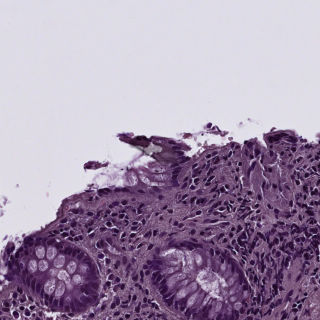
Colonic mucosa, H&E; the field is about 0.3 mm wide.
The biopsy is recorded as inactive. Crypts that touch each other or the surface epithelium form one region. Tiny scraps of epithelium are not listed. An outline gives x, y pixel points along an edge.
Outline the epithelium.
(5, 245) (1, 259) (7, 267) (9, 288) (19, 289) (51, 310) (72, 315) (84, 313) (98, 301) (99, 272) (82, 249) (45, 233) (28, 236) (17, 249) (13, 240)
(124, 135) (122, 140) (138, 148) (148, 160) (127, 169) (116, 191) (153, 206) (169, 197) (187, 176) (191, 164) (190, 150) (186, 144) (173, 138)
(149, 253) (144, 264) (148, 284) (176, 316) (242, 319) (254, 293) (241, 266) (226, 251) (191, 239) (169, 238)
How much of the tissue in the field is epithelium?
About 30%.